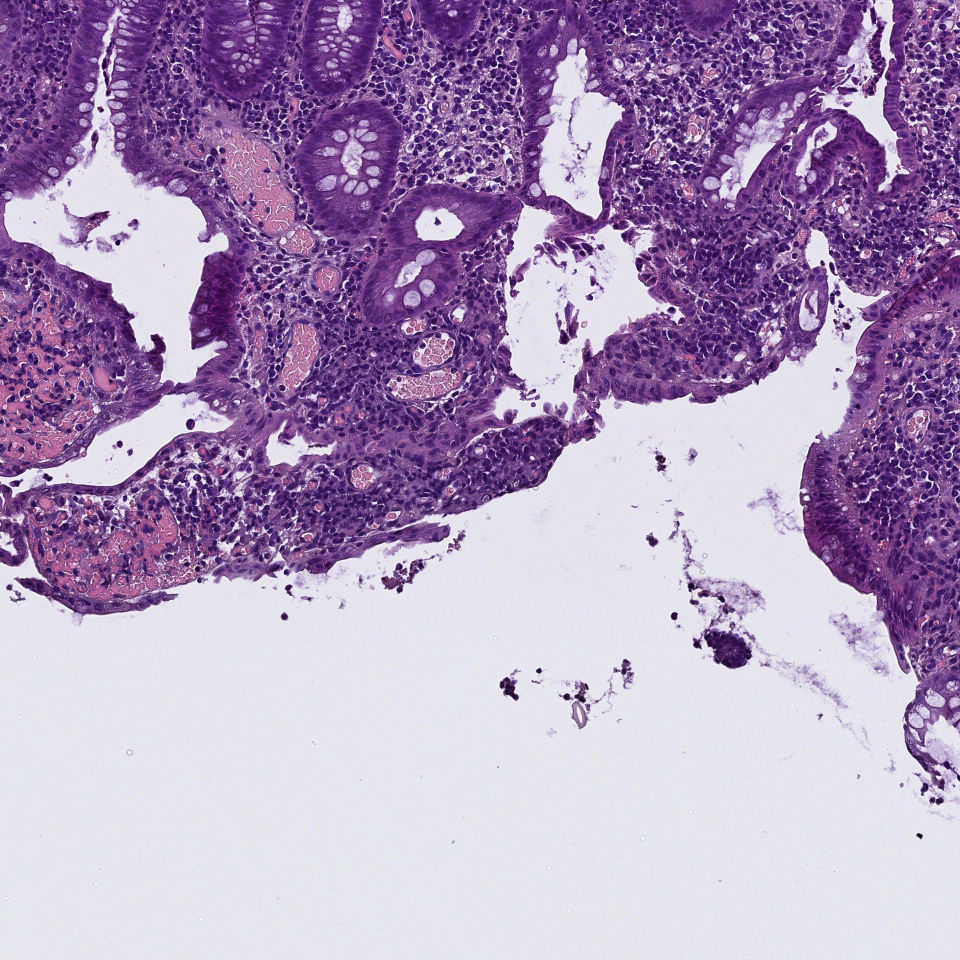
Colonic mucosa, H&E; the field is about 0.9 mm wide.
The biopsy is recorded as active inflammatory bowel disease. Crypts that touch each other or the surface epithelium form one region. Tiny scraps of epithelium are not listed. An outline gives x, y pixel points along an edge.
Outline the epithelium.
(81, 0) (79, 35) (47, 133) (0, 175) (0, 256) (36, 265) (86, 312) (110, 323) (128, 364) (127, 394) (45, 462) (5, 458) (0, 477) (84, 458) (98, 433) (138, 418) (164, 396) (195, 394) (230, 424) (177, 435) (116, 485) (43, 484) (15, 494) (0, 486) (0, 535) (8, 537) (0, 562) (15, 567) (26, 559) (25, 534) (14, 518) (34, 503) (64, 494) (117, 496) (185, 442) (241, 445) (252, 451) (255, 469) (276, 478) (374, 455) (442, 471) (473, 438) (514, 421) (512, 409) (500, 418) (494, 412) (505, 388) (524, 385) (505, 345) (493, 382) (430, 433) (313, 430) (268, 412) (230, 384) (246, 349) (237, 309) (252, 245) (198, 176) (152, 149) (140, 120) (141, 80) (170, 0); excluding (267, 456) (269, 439) (274, 434) (278, 436) (280, 442) (289, 441) (294, 435) (299, 435) (309, 442) (325, 443) (331, 448) (329, 453) (303, 456) (292, 465) (289, 463) (271, 464); excluding (102, 76) (113, 145) (124, 167) (150, 188) (189, 199) (209, 235) (221, 233) (227, 240) (224, 250) (205, 261) (191, 309) (194, 346) (214, 345) (215, 355) (189, 383) (161, 380) (162, 341) (155, 337) (150, 348) (138, 345) (134, 316) (113, 298) (110, 283) (15, 240) (5, 224) (9, 202) (53, 187) (80, 162)
(13, 0) (0, 0) (0, 63) (8, 58) (21, 32) (21, 14)
(296, 0) (210, 2) (202, 64) (223, 92) (239, 98) (266, 82) (282, 54)
(368, 99) (325, 118) (296, 158) (297, 174) (314, 214) (330, 233) (349, 239) (367, 234) (376, 224) (404, 138) (389, 112)
(382, 0) (310, 0) (302, 40) (302, 72) (321, 96) (340, 95) (365, 75) (378, 34)
(570, 0) (521, 0) (536, 11) (558, 12) (520, 52) (519, 197) (446, 184) (415, 189) (390, 217) (388, 249) (363, 288) (361, 308) (371, 323) (400, 323) (440, 303) (455, 287) (460, 254) (513, 219) (524, 203) (554, 219) (534, 246) (540, 257) (553, 261) (570, 251) (580, 263) (594, 252) (585, 237) (607, 224) (617, 146) (637, 123) (603, 42); excluding (462, 225) (458, 234) (448, 240) (424, 239) (419, 235) (417, 221) (425, 211) (436, 212) (441, 209) (451, 213); excluding (581, 50) (586, 58) (585, 90) (622, 109) (606, 141) (597, 183) (601, 209) (596, 217) (548, 194) (540, 176) (543, 142) (555, 120) (551, 107) (558, 66) (569, 56) (577, 57)
(414, 0) (428, 31) (448, 43) (459, 41) (473, 30) (482, 0)
(679, 11) (690, 28) (703, 34) (726, 22) (738, 0) (679, 0)
(913, 0) (891, 0) (888, 44) (892, 56) (885, 70) (883, 115) (896, 135) (900, 162) (909, 173) (898, 173) (888, 189) (881, 188) (889, 176) (883, 146) (855, 116) (822, 104) (822, 96) (841, 80) (850, 49) (864, 28) (869, 0) (848, 0) (837, 41) (824, 63) (825, 72) (761, 88) (720, 136) (695, 185) (709, 212) (726, 217) (741, 211) (772, 173) (777, 159) (786, 164) (781, 177) (784, 190) (802, 203) (825, 189) (836, 162) (846, 154) (855, 155) (865, 168) (868, 203) (886, 201) (915, 183) (920, 172) (916, 143) (901, 101) (905, 36) (916, 14); excluding (772, 143) (772, 147) (762, 158) (750, 176) (747, 184) (743, 186) (741, 181) (744, 154) (748, 152) (754, 144) (759, 144) (764, 141); excluding (829, 121) (837, 129) (835, 137) (821, 147) (813, 149) (810, 152) (809, 166) (806, 169) (807, 173) (803, 176) (797, 175) (796, 167) (806, 150) (807, 137) (816, 127)
(827, 269) (822, 266) (810, 269) (796, 294) (793, 315) (786, 332) (767, 362) (749, 376) (726, 383) (658, 382) (635, 378) (624, 370) (622, 349) (625, 341) (648, 328) (681, 328) (690, 321) (696, 309) (689, 297) (676, 286) (668, 269) (669, 257) (680, 247) (680, 240) (672, 229) (659, 231) (646, 252) (636, 259) (639, 278) (653, 298) (679, 307) (682, 316) (673, 320) (653, 315) (631, 324) (596, 354) (587, 345) (582, 350) (583, 368) (573, 379) (573, 391) (577, 394) (572, 422) (564, 432) (565, 441) (575, 444) (595, 437) (599, 431) (595, 424) (598, 423) (601, 427) (604, 425) (601, 415) (596, 411) (601, 400) (614, 398) (645, 405) (689, 396) (699, 404) (711, 404) (719, 396) (759, 383) (776, 371) (786, 359) (799, 362) (817, 346) (817, 337) (826, 322) (830, 299)
(959, 240) (945, 245) (915, 275) (891, 281) (886, 286) (891, 292) (865, 309) (867, 327) (847, 381) (850, 401) (844, 423) (811, 446) (799, 488) (804, 533) (811, 550) (838, 580) (876, 599) (897, 662) (906, 674) (911, 669) (906, 648) (921, 629) (921, 588) (896, 575) (862, 529) (853, 500) (839, 484) (839, 459) (877, 400) (884, 360) (896, 336) (915, 319) (959, 302)
(570, 303) (567, 304) (564, 310) (567, 327) (565, 330) (560, 330) (559, 342) (562, 344) (567, 343) (571, 338) (576, 336) (576, 330) (578, 326) (578, 323) (576, 321) (577, 316) (575, 315) (574, 317) (571, 317) (572, 305)
(16, 581) (23, 588) (43, 596) (49, 601) (58, 602) (73, 612) (83, 616) (105, 616) (117, 613) (140, 612) (151, 606) (157, 606) (175, 598) (173, 594) (159, 592) (155, 595) (148, 594) (133, 603) (122, 599) (89, 597) (77, 592) (72, 594) (68, 590) (55, 584) (50, 584) (37, 578) (18, 578)
(212, 575) (217, 581) (223, 577) (232, 580) (242, 576) (251, 576) (258, 581) (264, 575) (275, 577) (283, 566) (280, 563) (263, 563) (252, 556) (244, 556) (220, 566) (212, 572)
(450, 527) (447, 525) (440, 526) (437, 523) (424, 523) (391, 532) (370, 535) (337, 553) (304, 555) (289, 565) (298, 572) (307, 571) (313, 575) (323, 575) (337, 562) (361, 558) (367, 550) (384, 543) (397, 541) (407, 544) (413, 542) (439, 543) (449, 536)
(944, 670) (929, 677) (905, 711) (906, 746) (918, 759) (925, 756) (926, 735) (941, 717) (958, 732) (959, 739) (959, 674)
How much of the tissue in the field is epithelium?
About 35%.